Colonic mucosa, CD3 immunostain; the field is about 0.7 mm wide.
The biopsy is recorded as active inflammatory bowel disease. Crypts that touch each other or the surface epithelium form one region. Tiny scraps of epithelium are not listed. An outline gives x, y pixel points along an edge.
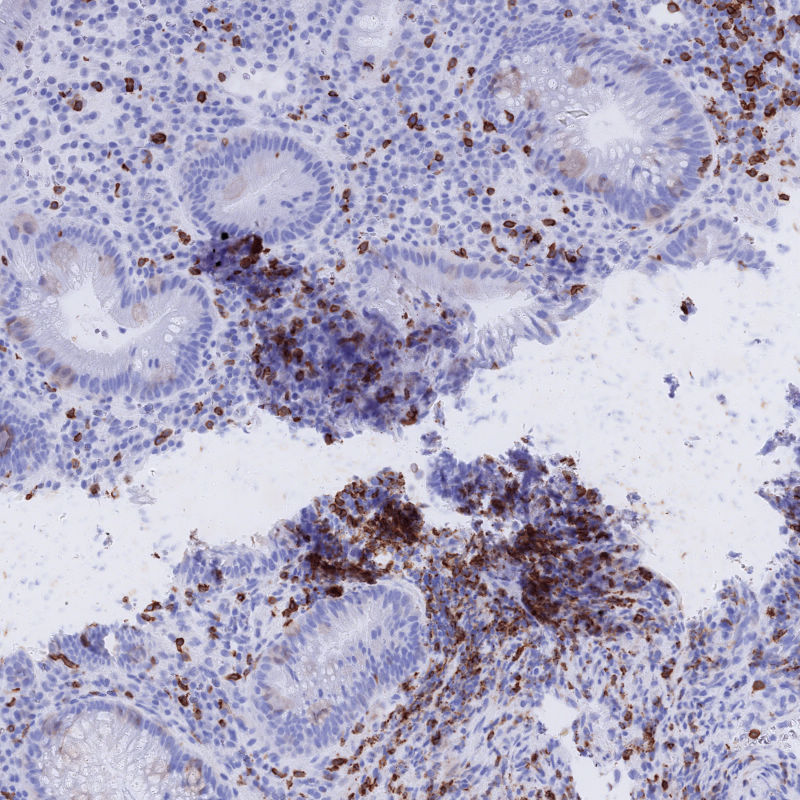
Epithelium makes up about 30% of the tissue, in 13 regions, 6 cut by the border.
Epithelium:
(49, 0) (1, 1) (0, 86) (27, 48) (27, 38)
(396, 0) (351, 0) (337, 31) (334, 56) (339, 62) (347, 63) (354, 70) (369, 70) (384, 56) (398, 22) (393, 8)
(507, 35) (482, 71) (475, 107) (539, 174) (643, 223) (697, 191) (713, 140) (678, 80) (561, 11); excluding (581, 92) (599, 88) (623, 103) (629, 102) (631, 109) (642, 115) (636, 122) (642, 128) (642, 140) (613, 156) (597, 155) (593, 149) (586, 149) (582, 133) (569, 127) (584, 115) (590, 103) (597, 103) (600, 98) (596, 94) (582, 95)
(7, 221) (0, 317) (58, 388) (147, 402) (195, 380) (217, 325) (205, 287) (180, 275) (136, 285) (117, 240) (93, 224); excluding (45, 302) (65, 292) (76, 275) (75, 268) (80, 273) (92, 270) (96, 273) (93, 282) (106, 294) (105, 301) (112, 304) (109, 312) (117, 323) (132, 326) (151, 321) (156, 316) (161, 320) (150, 343) (135, 345) (114, 355) (96, 354) (73, 346) (47, 325) (47, 320) (57, 310) (46, 306)
(301, 139) (249, 129) (193, 151) (177, 172) (193, 224) (235, 257) (311, 237) (333, 204) (334, 177); excluding (294, 191) (292, 195) (277, 199) (276, 201) (280, 209) (278, 212) (274, 210) (256, 212) (240, 210) (234, 212) (226, 211) (227, 207) (240, 200) (250, 188) (258, 186) (264, 177) (271, 178) (277, 176) (284, 187) (288, 187)
(351, 275) (354, 304) (376, 330) (398, 336) (401, 325) (427, 321) (438, 306) (444, 321) (466, 327) (450, 371) (467, 382) (514, 361) (519, 339) (551, 344) (561, 336) (558, 323) (583, 310) (573, 287) (544, 288) (506, 264) (397, 243) (369, 251); excluding (532, 299) (530, 305) (510, 311) (513, 318) (511, 324) (501, 318) (494, 327) (488, 325) (481, 328) (477, 333) (475, 332) (477, 318) (470, 305) (471, 302) (487, 301) (505, 295) (513, 296) (517, 292) (524, 292)
(774, 263) (766, 258) (766, 251) (754, 245) (749, 235) (740, 233) (738, 225) (719, 213) (713, 213) (684, 227) (650, 256) (643, 271) (655, 276) (669, 266) (688, 270) (701, 261) (709, 263) (713, 259) (721, 259) (725, 264) (732, 262) (742, 272) (754, 270) (767, 279)
(0, 391) (0, 480) (25, 480) (50, 463) (53, 436) (27, 406)
(311, 516) (306, 508) (301, 508) (290, 518) (278, 522) (265, 536) (254, 536) (250, 547) (235, 541) (211, 546) (200, 540) (183, 554) (174, 572) (198, 592) (209, 593) (230, 583) (271, 578) (297, 560) (305, 549)
(41, 645) (51, 661) (72, 672) (132, 670) (145, 653) (141, 631) (135, 626) (95, 622) (72, 634) (50, 638)
(412, 596) (385, 585) (319, 603) (269, 647) (250, 696) (281, 753) (307, 759) (342, 745) (373, 698) (417, 673) (424, 626)
(24, 648) (6, 657) (0, 663) (0, 671) (5, 675) (6, 685) (11, 690) (28, 688) (36, 680) (34, 661)
(26, 739) (34, 799) (137, 799) (126, 786) (136, 778) (147, 799) (240, 799) (164, 723) (128, 704) (62, 704)